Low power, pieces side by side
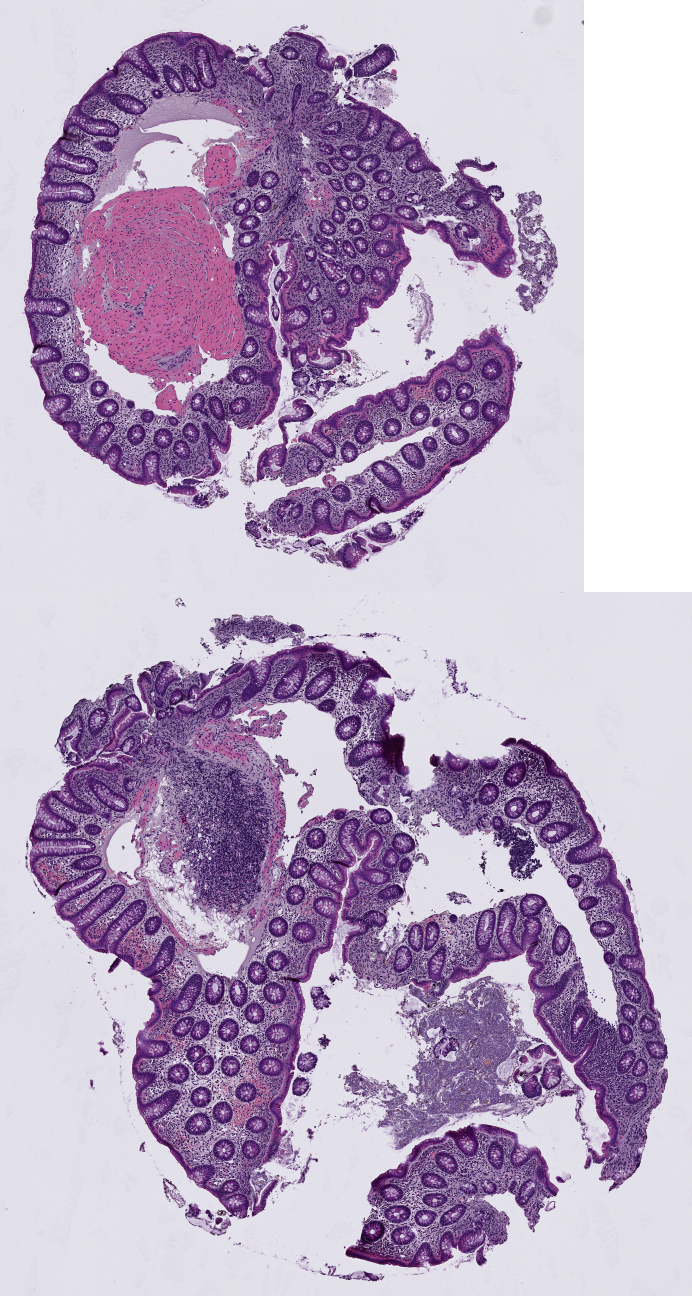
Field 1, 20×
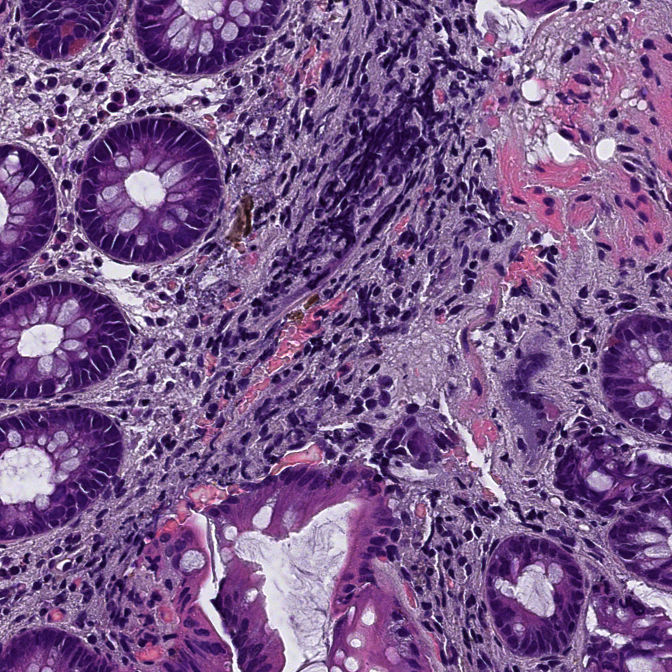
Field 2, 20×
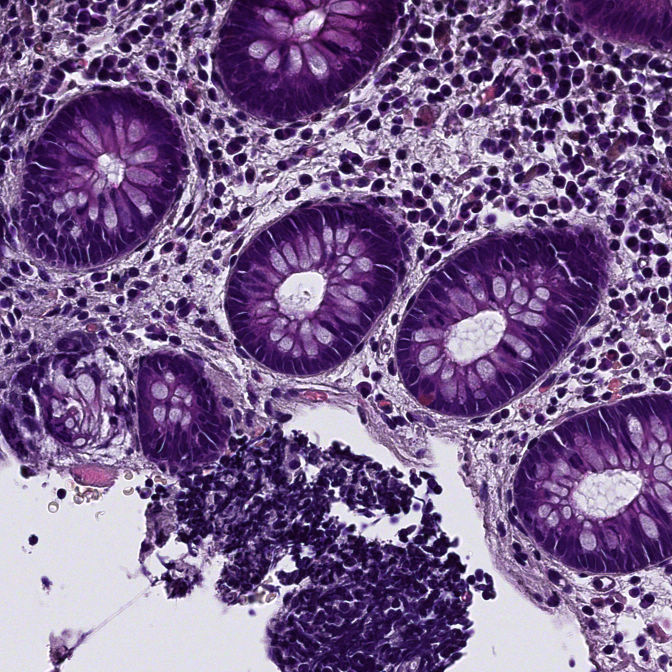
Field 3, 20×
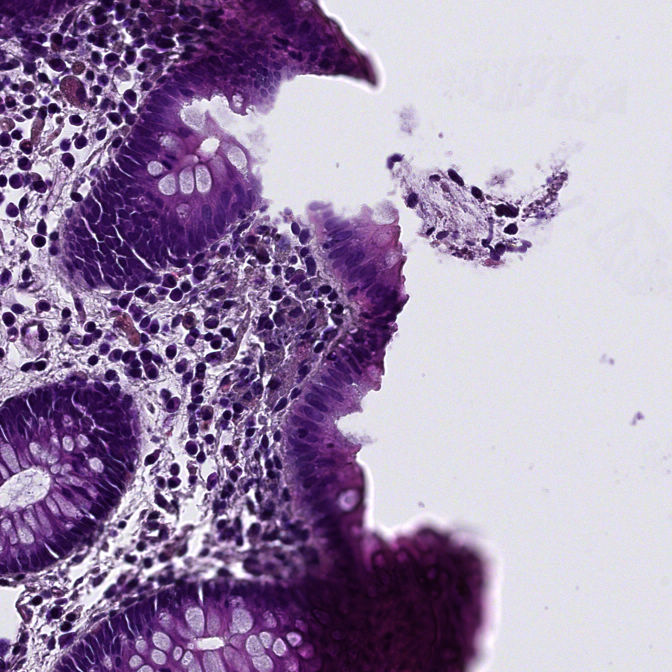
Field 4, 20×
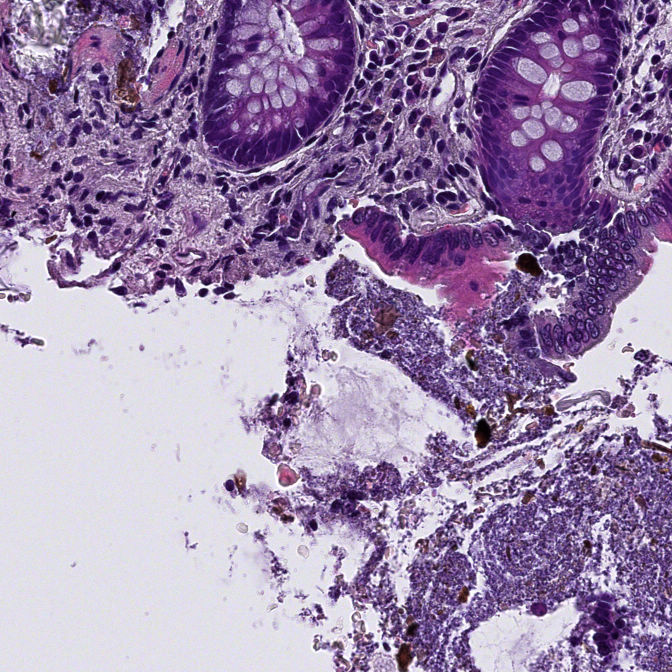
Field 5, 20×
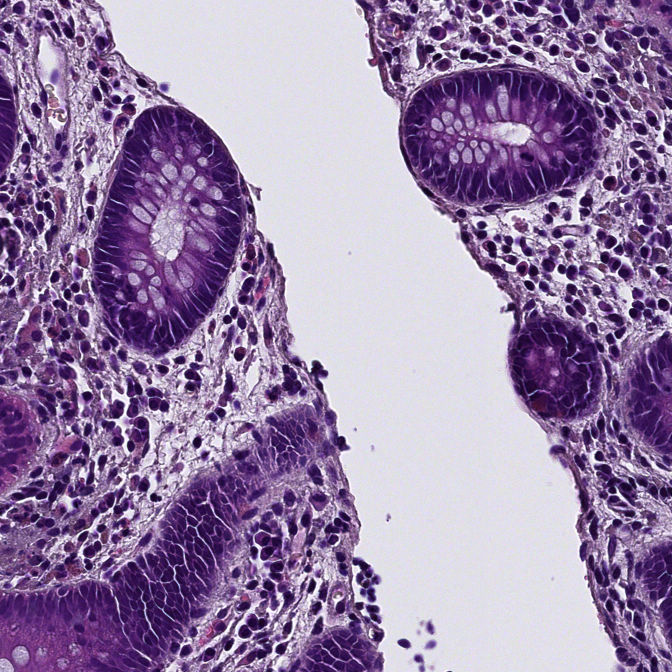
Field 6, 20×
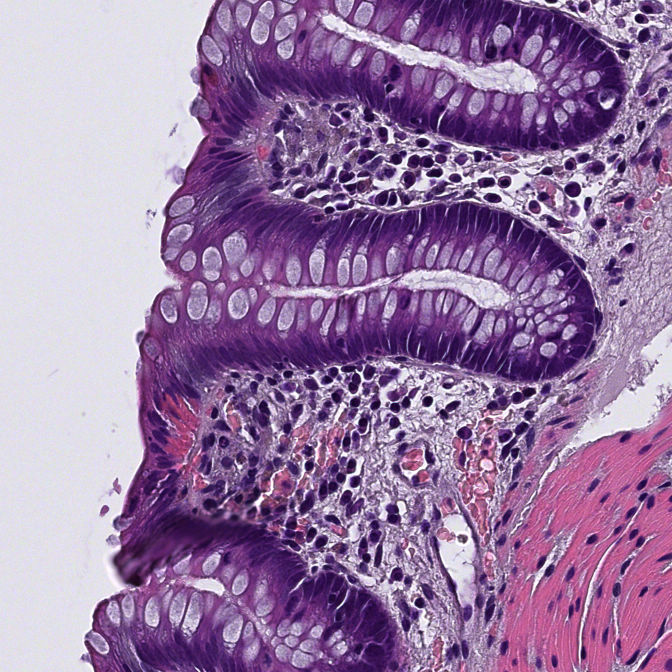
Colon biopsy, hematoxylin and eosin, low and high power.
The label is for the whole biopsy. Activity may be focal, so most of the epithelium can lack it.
No active colitis: no neutrophils within the epithelium.